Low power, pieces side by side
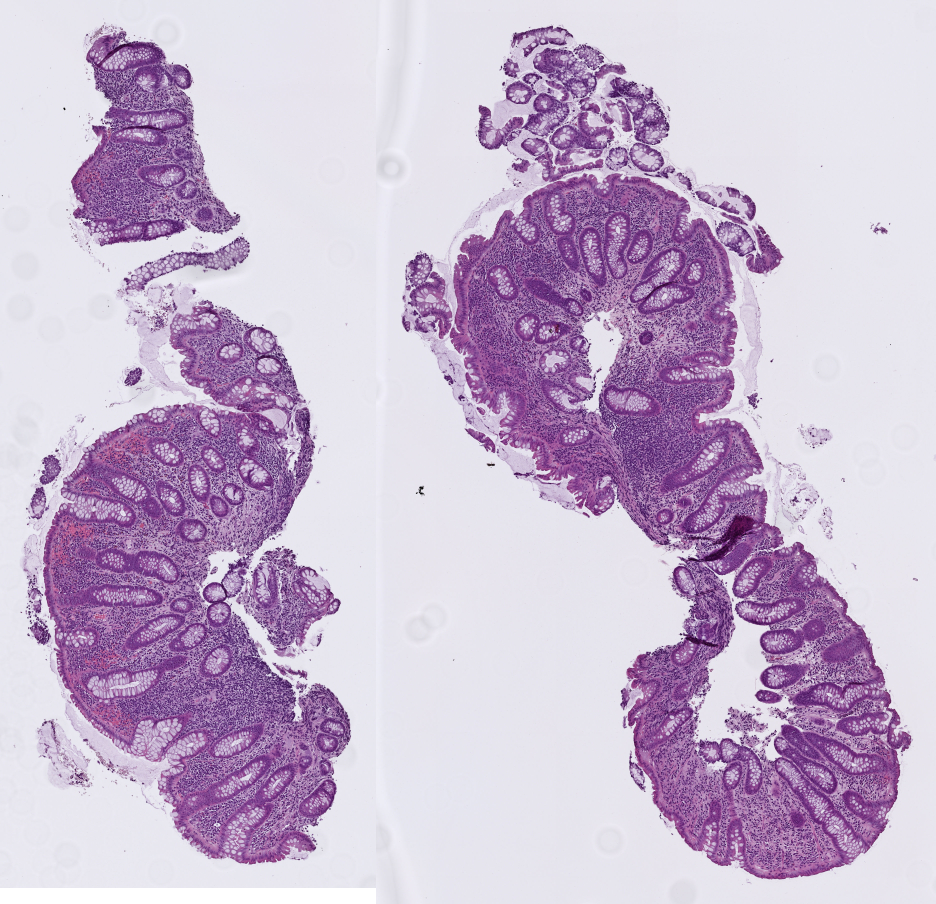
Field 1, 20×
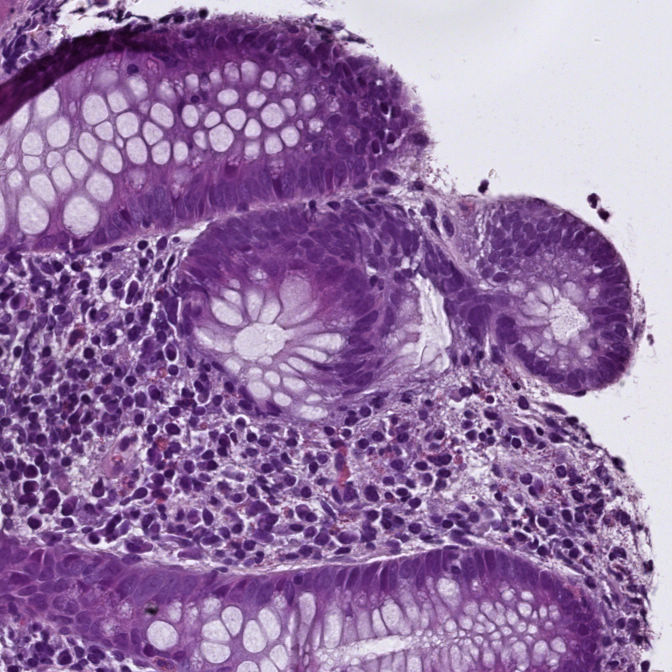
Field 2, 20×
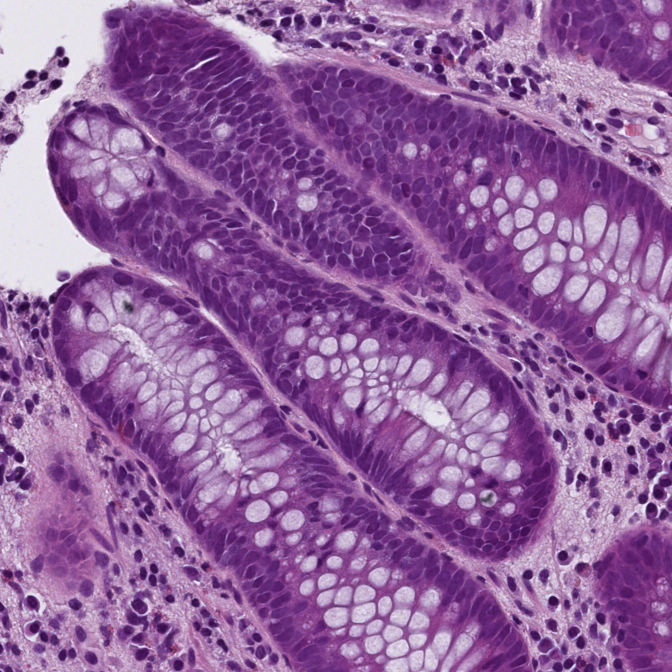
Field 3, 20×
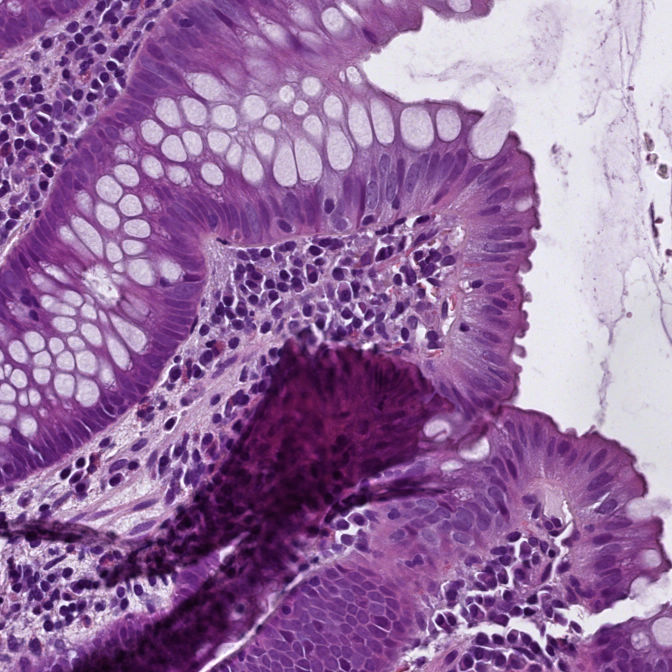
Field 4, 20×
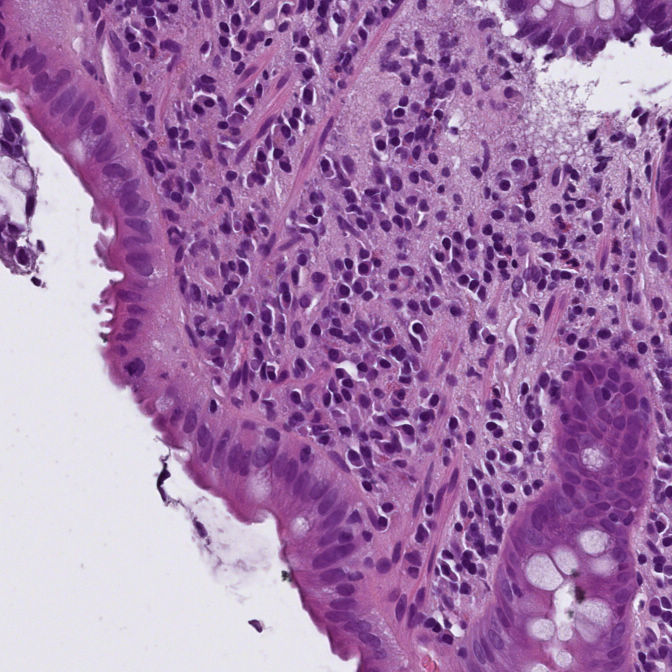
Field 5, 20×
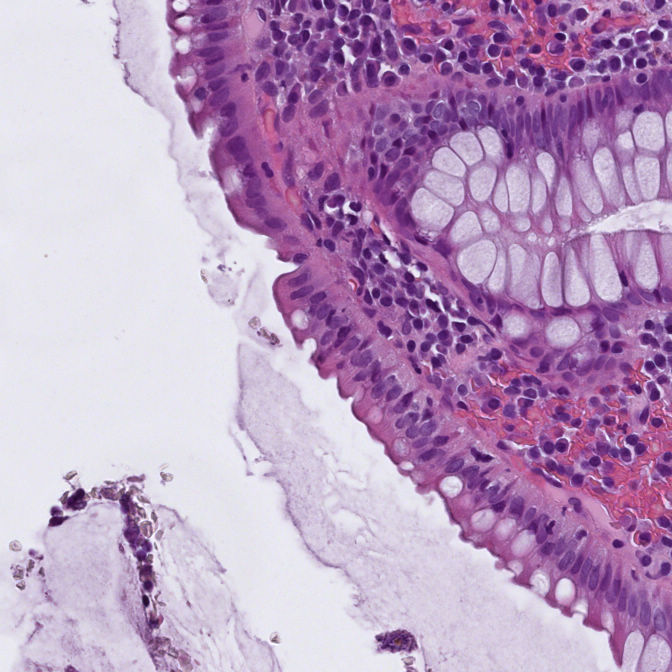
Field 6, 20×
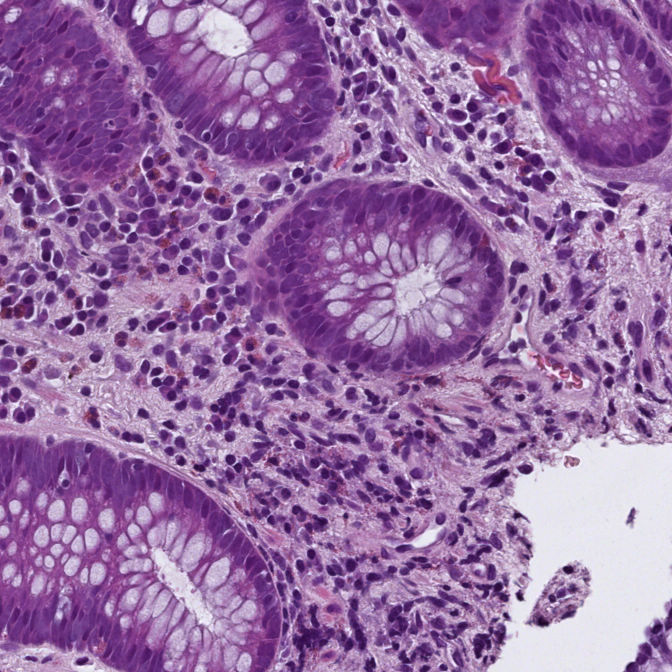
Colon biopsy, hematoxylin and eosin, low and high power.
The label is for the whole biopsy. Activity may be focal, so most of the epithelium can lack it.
Active colitis: neutrophils are present within the epithelium.